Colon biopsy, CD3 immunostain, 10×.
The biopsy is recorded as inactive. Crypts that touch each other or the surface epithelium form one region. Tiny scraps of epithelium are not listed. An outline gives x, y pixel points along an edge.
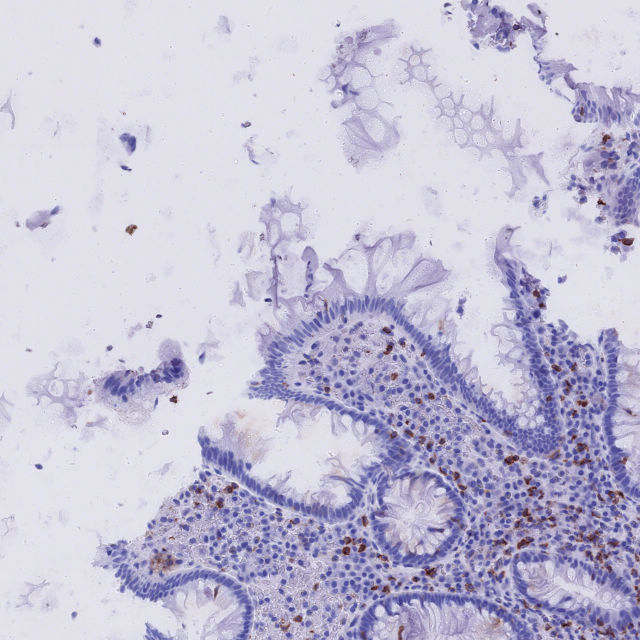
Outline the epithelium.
392,24 363,28 353,35 346,35 338,42 334,61 328,67 329,76 333,79 332,91 341,95 336,103 338,106 352,106 363,97 355,85 355,71 358,68 367,68 363,61 367,51 378,55 378,44 395,35
461,1 462,7 468,11 467,26 475,49 478,50 480,40 488,36 488,43 505,53 516,47 517,35 530,33 532,46 537,52 534,60 541,79 557,97 571,104 570,114 576,124 593,124 599,130 607,131 639,130 639,92 626,85 608,87 577,81 572,74 575,72 572,63 563,59 540,58 542,40 547,33 546,15 535,4 531,3 527,7 541,20 540,24 525,16 515,20 505,9 491,5 490,0
518,262 508,256 503,244 496,246 491,268 507,293 502,299 502,321 492,330 506,331 509,349 501,352 499,358 520,375 513,385 520,396 509,400 482,380 471,354 463,356 456,351 461,342 451,308 446,307 430,320 433,305 409,302 410,295 428,292 447,280 448,272 441,264 415,263 387,290 378,285 379,275 371,268 366,285 357,291 341,269 332,263 321,263 311,249 300,295 285,297 282,284 272,285 271,308 274,313 282,311 283,316 276,326 266,324 258,333 263,365 248,386 248,396 282,402 280,418 296,425 328,414 331,432 350,430 363,446 372,447 372,459 359,459 353,475 338,463 320,479 318,490 299,492 288,484 288,475 262,478 253,474 263,453 250,448 247,431 226,422 219,437 204,429 199,432 197,439 204,462 268,501 326,523 353,521 368,489 376,484 377,504 370,519 379,546 406,566 417,567 445,558 466,527 460,495 440,476 417,467 405,441 378,419 305,391 295,378 295,367 301,353 332,329 357,320 382,320 415,345 442,383 523,453 554,457 567,438 557,390 520,292
639,168 625,178 611,202 609,215 618,226 635,226 639,222
186,363 178,350 169,348 160,364 147,372 106,370 94,380 93,390 101,403 121,414 141,412 146,402 155,402 187,379
613,326 602,334 608,380 603,429 615,482 639,500 639,362 633,361 639,352 628,348
99,548 96,565 113,572 120,593 129,592 137,599 154,604 160,601 177,619 185,616 179,597 194,595 200,607 213,603 226,613 213,626 207,620 200,639 250,639 254,606 248,591 239,582 210,569 156,577 144,570 142,558 125,542
145,625 143,639 188,639 185,630 182,628 176,634 172,635 169,632 165,633 149,622
358,624 360,639 534,639 499,605 449,593 393,595 374,603
511,563 514,585 541,610 614,632 639,620 639,593 610,567 544,551 523,552
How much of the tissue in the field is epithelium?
About 45%.